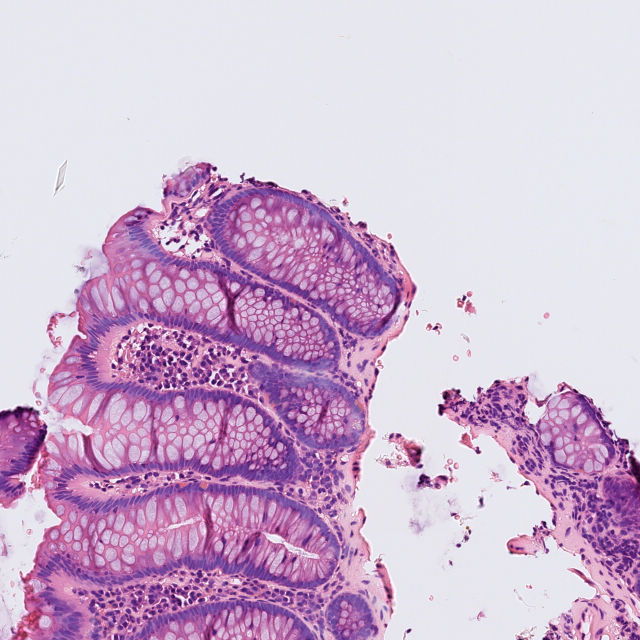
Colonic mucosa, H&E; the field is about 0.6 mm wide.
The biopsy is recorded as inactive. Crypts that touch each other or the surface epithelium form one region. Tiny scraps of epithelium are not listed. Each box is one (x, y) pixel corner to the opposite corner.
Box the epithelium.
(17, 185) to (403, 639)
(163, 162) to (213, 203)
(0, 407) to (47, 508)
(535, 389) to (617, 477)
(602, 475) to (639, 546)
(125, 598) to (318, 639)
(326, 592) to (377, 639)
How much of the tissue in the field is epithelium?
About 60%.